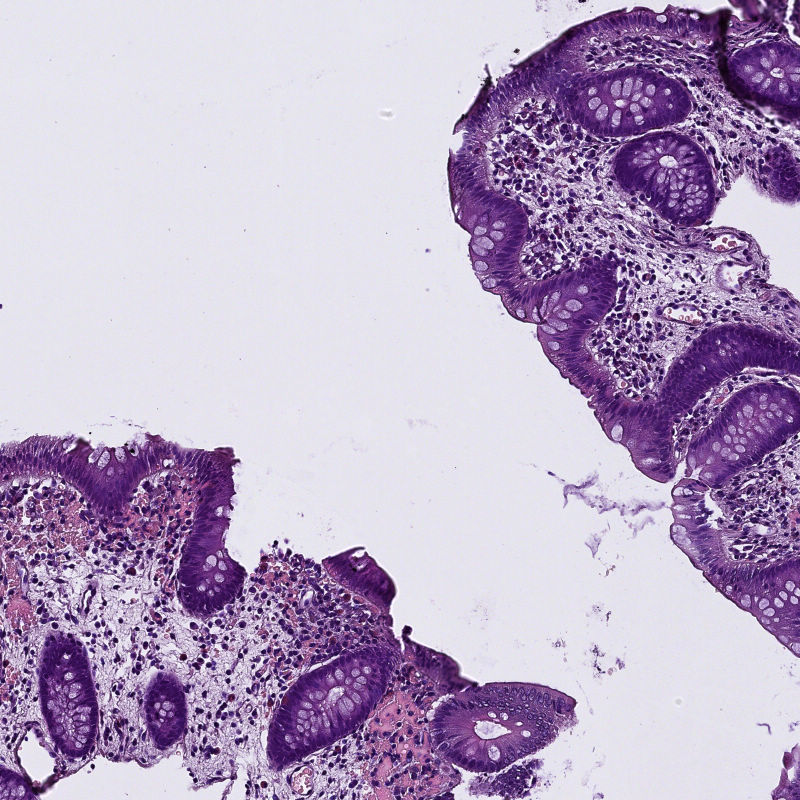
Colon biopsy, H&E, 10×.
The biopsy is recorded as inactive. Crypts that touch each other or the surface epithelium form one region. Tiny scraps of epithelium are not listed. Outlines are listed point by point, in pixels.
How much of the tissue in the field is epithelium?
About 45%.
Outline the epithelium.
(609, 12) (570, 28) (482, 88) (457, 126) (462, 143) (448, 159) (450, 202) (469, 235) (469, 255) (484, 289) (497, 295) (514, 318) (536, 327) (550, 362) (589, 400) (606, 435) (628, 450) (637, 469) (656, 482) (674, 483) (673, 542) (712, 586) (799, 658) (799, 557) (769, 566) (733, 561) (705, 499) (799, 432) (799, 393) (778, 383) (748, 386) (679, 457) (673, 442) (675, 424) (726, 378) (750, 368) (799, 377) (799, 344) (756, 326) (722, 325) (707, 330) (673, 363) (655, 398) (629, 400) (588, 347) (616, 296) (613, 256) (589, 258) (546, 281) (529, 279) (522, 266) (529, 221) (521, 206) (490, 182) (487, 150) (497, 125) (524, 100) (548, 98) (595, 135) (643, 135) (619, 152) (613, 174) (623, 189) (639, 193) (660, 216) (689, 228) (713, 215) (718, 190) (707, 156) (687, 136) (660, 131) (686, 120) (693, 103) (688, 90) (641, 66) (594, 71) (584, 64) (583, 52) (591, 40) (637, 32) (719, 39) (760, 21) (760, 0) (727, 0) (728, 8) (712, 13) (640, 6)
(724, 67) (724, 82) (737, 98) (799, 120) (799, 48) (777, 41) (758, 43) (738, 52)
(778, 146) (768, 152) (765, 170) (775, 196) (792, 203) (799, 198) (799, 163) (790, 150)
(0, 450) (0, 488) (21, 479) (61, 478) (102, 516) (112, 520) (123, 516) (144, 478) (162, 472) (179, 474) (196, 488) (194, 524) (178, 572) (180, 601) (190, 614) (202, 619) (231, 602) (241, 590) (246, 570) (226, 547) (236, 488) (234, 463) (224, 452) (187, 448) (158, 436) (115, 448) (36, 435)
(56, 633) (48, 637) (39, 663) (40, 709) (55, 746) (77, 759) (94, 748) (100, 708) (87, 651) (71, 635)
(266, 753) (280, 771) (352, 733) (381, 702) (402, 657) (447, 696) (429, 724) (431, 745) (475, 773) (500, 771) (547, 746) (573, 721) (576, 701) (535, 683) (479, 685) (444, 653) (400, 642) (389, 630) (302, 676) (273, 716)
(323, 560) (324, 567) (337, 582) (383, 611) (390, 609) (397, 593) (390, 576) (369, 555) (357, 555) (349, 550)
(0, 765) (0, 799) (38, 799) (38, 792) (27, 776)
(160, 673) (147, 688) (143, 720) (152, 741) (167, 749) (185, 733) (189, 710) (179, 680) (170, 673)
(799, 749) (784, 758) (779, 784) (772, 794) (772, 799) (799, 799)